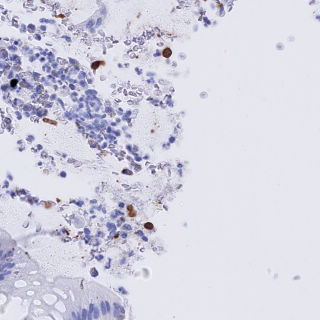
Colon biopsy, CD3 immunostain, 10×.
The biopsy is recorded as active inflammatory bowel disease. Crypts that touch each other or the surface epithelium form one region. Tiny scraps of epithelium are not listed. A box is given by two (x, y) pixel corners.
Epithelium:
(0, 225)-(131, 319)
Epithelium makes up about 15% of the tissue, in 1 region, 1 cut by the border.